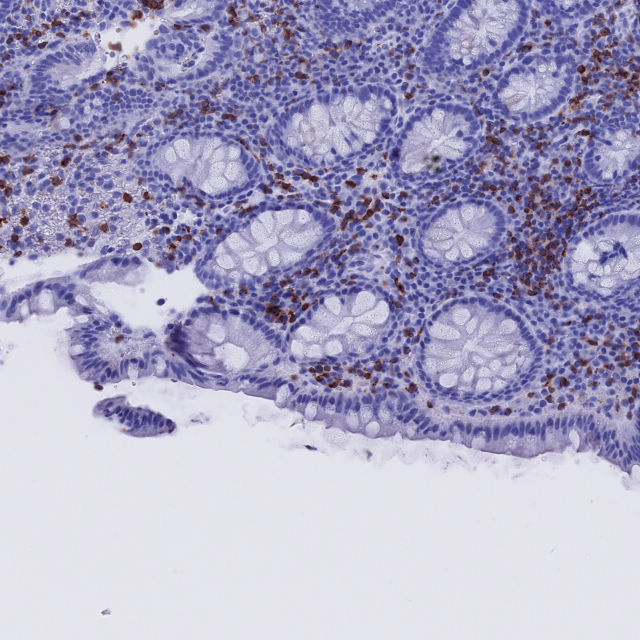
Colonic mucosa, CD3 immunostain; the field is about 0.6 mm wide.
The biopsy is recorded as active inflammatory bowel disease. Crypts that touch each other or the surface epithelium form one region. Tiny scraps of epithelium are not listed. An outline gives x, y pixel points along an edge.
Epithelium makes up about 50% of the tissue, in 15 regions, 7 cut by the border.
Epithelium:
(226, 0) (165, 4) (155, 16) (160, 23) (155, 35) (133, 56) (136, 74) (114, 86) (86, 90) (105, 75) (104, 53) (91, 40) (67, 42) (34, 66) (23, 98) (0, 111) (0, 146) (21, 152) (79, 142) (150, 117) (161, 89) (207, 77) (230, 57) (234, 39) (219, 27)
(397, 100) (380, 85) (326, 91) (286, 109) (268, 138) (285, 158) (311, 168) (332, 168) (381, 141) (397, 112)
(313, 17) (327, 38) (357, 37) (404, 0) (314, 0)
(473, 113) (459, 104) (434, 102) (413, 114) (390, 153) (395, 177) (422, 182) (463, 162) (477, 144) (479, 123)
(524, 0) (459, 0) (432, 32) (422, 64) (437, 77) (452, 77) (494, 62) (527, 24)
(574, 58) (559, 53) (527, 57) (500, 79) (492, 95) (494, 106) (514, 121) (530, 122) (551, 114) (572, 89) (578, 71)
(547, 14) (555, 19) (571, 17) (580, 18) (594, 12) (609, 0) (537, 0)
(630, 112) (611, 117) (589, 133) (584, 169) (598, 183) (618, 185) (639, 169) (639, 119)
(0, 295) (1, 323) (21, 324) (32, 316) (49, 317) (65, 308) (72, 320) (64, 330) (68, 358) (79, 377) (97, 391) (129, 380) (135, 371) (140, 381) (151, 377) (271, 401) (279, 409) (298, 413) (302, 421) (320, 422) (371, 440) (399, 435) (411, 442) (449, 442) (518, 459) (563, 454) (571, 448) (577, 453) (592, 452) (630, 476) (639, 468) (639, 407) (629, 425) (581, 411) (476, 422) (443, 419) (416, 395) (401, 389) (329, 393) (287, 377) (284, 367) (344, 367) (384, 351) (399, 326) (402, 309) (374, 283) (319, 292) (285, 333) (238, 307) (198, 306) (174, 324) (163, 344) (147, 343) (125, 354) (110, 344) (111, 334) (124, 323) (121, 315) (107, 308) (92, 289) (96, 284) (141, 283) (147, 265) (136, 255) (102, 257)
(130, 172) (140, 185) (162, 184) (205, 200) (224, 200) (250, 189) (259, 167) (236, 139) (220, 131) (192, 129) (152, 144)
(335, 223) (307, 203) (262, 202) (233, 218) (208, 243) (194, 274) (204, 286) (225, 295) (254, 292) (307, 266) (328, 249)
(502, 210) (477, 198) (448, 203) (420, 225) (416, 252) (425, 264) (442, 271) (490, 261) (506, 230)
(637, 214) (610, 215) (570, 243) (564, 256) (564, 276) (570, 290) (593, 301) (607, 302) (639, 285)
(432, 313) (413, 365) (434, 397) (490, 403) (524, 392) (536, 381) (544, 349) (508, 307) (469, 296)
(95, 407) (98, 416) (117, 422) (125, 434) (136, 438) (161, 437) (176, 431) (170, 418) (147, 407) (133, 406) (123, 396) (107, 397)